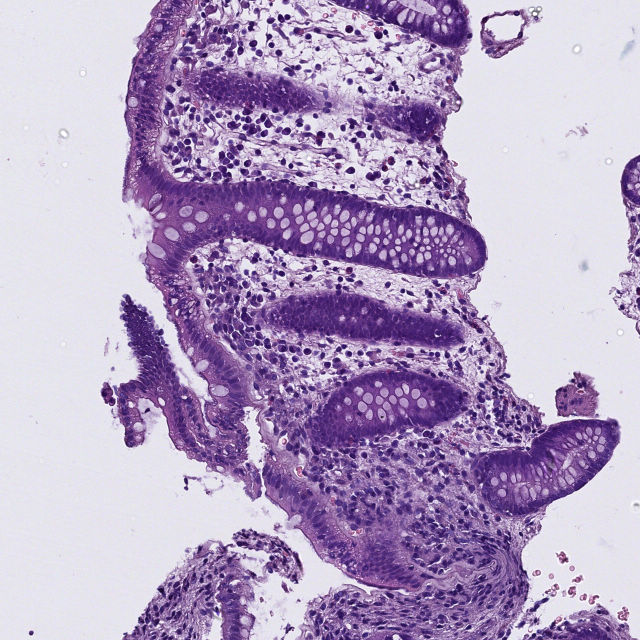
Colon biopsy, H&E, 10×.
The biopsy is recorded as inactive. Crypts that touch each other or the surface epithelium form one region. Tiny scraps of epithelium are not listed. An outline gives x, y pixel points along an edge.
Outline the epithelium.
160,0 132,62 124,111 129,152 123,187 149,214 152,238 145,254 146,273 163,295 178,344 206,383 208,398 203,400 180,380 164,332 128,295 122,318 137,374 115,392 105,384 101,395 117,406 129,446 145,442 148,416 159,410 178,450 242,481 251,500 266,497 320,558 372,585 416,592 427,576 404,557 393,527 353,536 322,495 289,466 271,456 261,467 246,461 251,383 210,332 203,307 186,280 186,264 206,244 242,239 301,257 445,280 467,276 485,265 484,239 467,223 426,207 382,205 283,180 219,184 177,180 157,156 166,68 195,0
187,84 188,90 201,100 234,109 305,114 328,110 336,101 326,90 270,73 211,69 195,75
328,0 445,48 464,45 472,33 460,0
381,107 378,118 382,125 421,142 434,138 445,121 438,108 425,101 405,101
639,156 633,158 625,167 621,179 623,195 637,206 639,206
258,315 264,325 281,332 359,343 448,349 461,344 466,334 465,328 452,321 342,291 293,294 263,308
466,394 414,371 366,372 331,396 306,423 307,435 315,445 334,448 410,428 429,429 458,417
615,427 601,419 561,422 526,452 502,450 476,460 471,467 472,478 480,496 493,510 520,519 579,491 609,462 618,444
227,576 218,585 215,593 221,604 220,639 250,639 256,621 248,609 247,602 253,598 253,590 243,577
561,639 613,639 613,638 597,626 586,625 575,629
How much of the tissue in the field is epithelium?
About 40%.